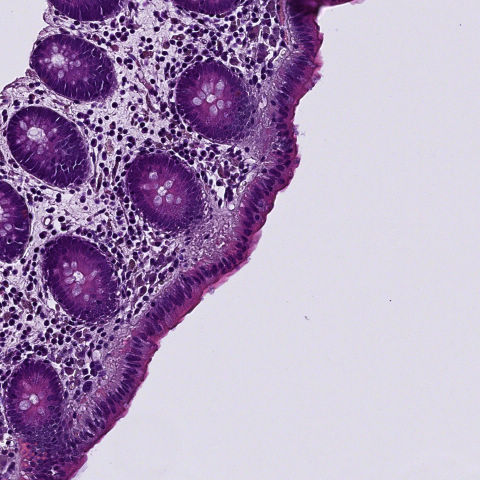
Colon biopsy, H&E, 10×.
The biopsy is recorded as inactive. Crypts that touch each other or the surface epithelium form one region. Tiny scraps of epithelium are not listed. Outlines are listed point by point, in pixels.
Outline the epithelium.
357,0 288,0 292,45 261,107 219,63 199,63 179,79 175,99 185,120 208,139 256,147 262,166 231,212 230,228 154,299 115,352 108,378 77,411 67,410 62,382 47,363 28,360 13,373 4,406 21,445 16,479 72,479 126,415 162,340 247,262 300,161 295,115 321,64 318,17 324,7
18,111 7,127 7,144 15,159 26,171 51,186 74,188 82,185 92,166 88,149 76,127 46,107 25,107
37,44 31,65 60,96 78,103 101,102 117,89 114,63 97,46 67,34 55,34
47,0 61,14 82,22 96,22 112,17 123,8 126,0
170,0 184,10 208,15 233,10 241,0
0,181 0,260 10,262 24,252 32,223 24,199
58,237 42,262 42,274 55,299 67,313 86,322 112,317 119,303 119,286 107,259 83,239
138,157 130,165 126,186 141,214 158,229 173,234 200,224 205,212 204,190 193,172 165,153
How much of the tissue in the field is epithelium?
About 50%.